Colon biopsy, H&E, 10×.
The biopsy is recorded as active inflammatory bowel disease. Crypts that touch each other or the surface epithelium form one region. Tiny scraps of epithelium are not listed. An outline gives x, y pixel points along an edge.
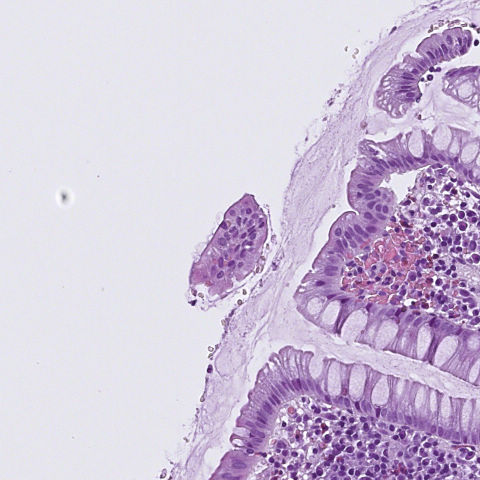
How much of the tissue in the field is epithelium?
About 40%.
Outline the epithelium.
364,140 347,185 350,209 331,226 311,271 296,291 298,309 306,319 335,335 354,313 362,313 363,336 391,326 395,333 386,350 434,366 479,389 478,333 381,299 356,298 340,287 344,264 379,236 394,210 396,196 381,183 389,182 393,173 401,175 422,167 437,171 448,166 479,187 479,136 452,126 449,141 442,147 436,143 435,129 430,133 422,129 418,138 410,131 385,141
477,39 461,27 427,37 417,46 414,56 408,53 381,80 375,93 379,106 398,117 405,114 420,99 424,76 442,62 466,54 478,43
449,69 442,78 442,92 460,104 475,109 479,115 479,66 466,65
251,196 239,200 226,211 190,271 190,278 204,285 212,294 219,295 231,289 236,282 247,277 261,259 269,221
209,479 249,479 282,410 302,397 479,446 479,399 452,397 414,379 384,375 367,364 326,357 315,376 314,354 286,347 274,353 256,376 232,430 231,447